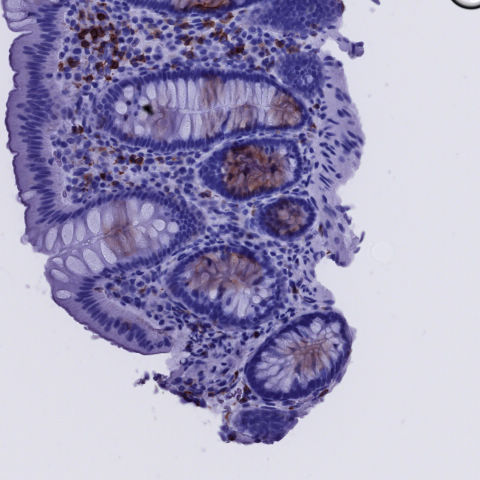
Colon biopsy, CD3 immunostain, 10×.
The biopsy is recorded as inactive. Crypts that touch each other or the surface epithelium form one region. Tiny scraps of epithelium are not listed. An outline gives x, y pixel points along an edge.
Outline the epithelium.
0,0 14,35 8,146 26,238 47,258 52,297 90,331 125,350 168,354 179,344 175,330 156,329 119,307 102,284 114,274 163,262 204,230 204,216 171,195 140,188 108,193 77,208 64,202 49,139 71,115 55,73 64,11 73,0
327,73 309,53 283,59 280,72 288,87 246,71 160,70 116,83 96,100 93,111 102,130 127,144 157,153 203,149 255,132 299,132 309,116 296,94 320,96
115,0 173,16 221,16 260,3 249,14 255,23 274,31 309,35 329,28 339,21 343,13 340,0
169,274 172,295 221,327 261,324 277,312 286,294 285,280 269,259 239,245 198,250
306,159 290,139 247,139 215,152 200,172 212,191 244,201 292,187 306,170
260,210 257,215 259,229 272,238 282,241 299,239 310,230 315,221 314,208 308,201 299,197 282,197
345,318 334,311 316,311 277,330 245,368 252,388 266,399 287,401 323,388 341,375 352,353 352,332
236,422 240,432 254,442 279,440 289,429 286,417 274,410 247,410
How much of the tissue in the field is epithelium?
About 55%.